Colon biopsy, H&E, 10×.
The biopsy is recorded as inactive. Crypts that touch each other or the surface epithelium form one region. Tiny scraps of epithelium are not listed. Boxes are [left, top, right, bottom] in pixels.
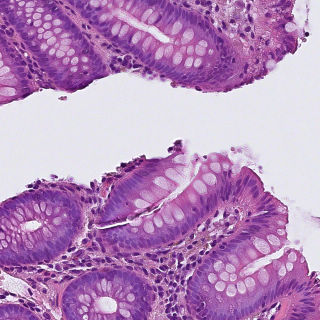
Epithelium:
[0, 30, 34, 106]
[0, 0, 107, 93]
[63, 0, 299, 93]
[0, 189, 85, 269]
[97, 147, 319, 319]
[0, 303, 41, 319]
[60, 268, 156, 319]
Epithelium makes up about 70% of the tissue, in 7 regions, 7 cut by the border.